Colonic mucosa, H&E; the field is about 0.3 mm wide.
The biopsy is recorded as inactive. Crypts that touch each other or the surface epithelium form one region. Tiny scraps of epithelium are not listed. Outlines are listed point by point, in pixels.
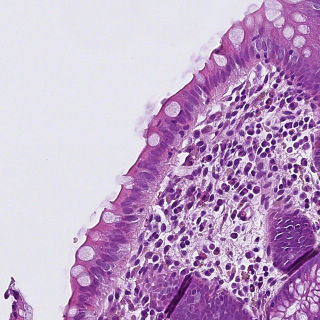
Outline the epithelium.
319,0 271,0 278,6 273,18 263,4 235,23 205,66 162,103 116,199 76,252 63,319 96,319 125,269 175,147 214,101 255,66 281,70 309,93 319,114
272,206 266,218 268,244 286,281 264,319 319,319 319,245 313,226 293,206
152,289 169,319 253,319 238,299 192,274 164,275
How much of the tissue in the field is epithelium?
About 45%.